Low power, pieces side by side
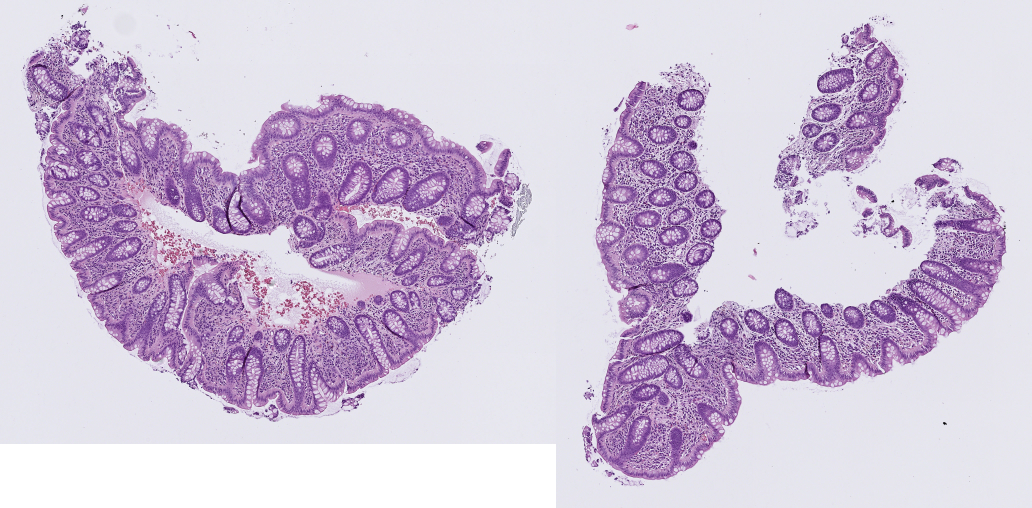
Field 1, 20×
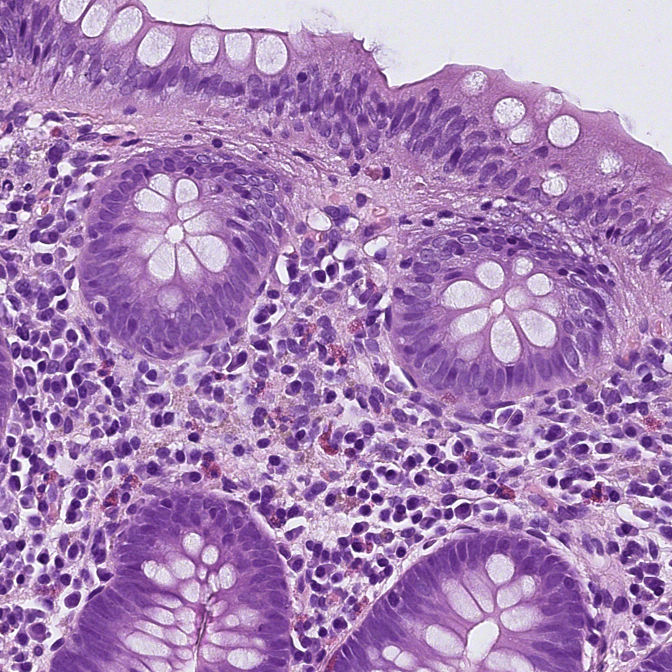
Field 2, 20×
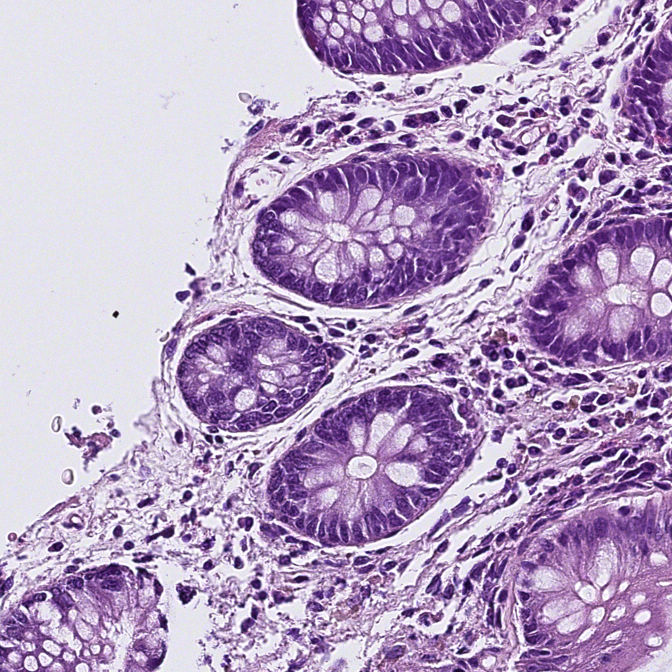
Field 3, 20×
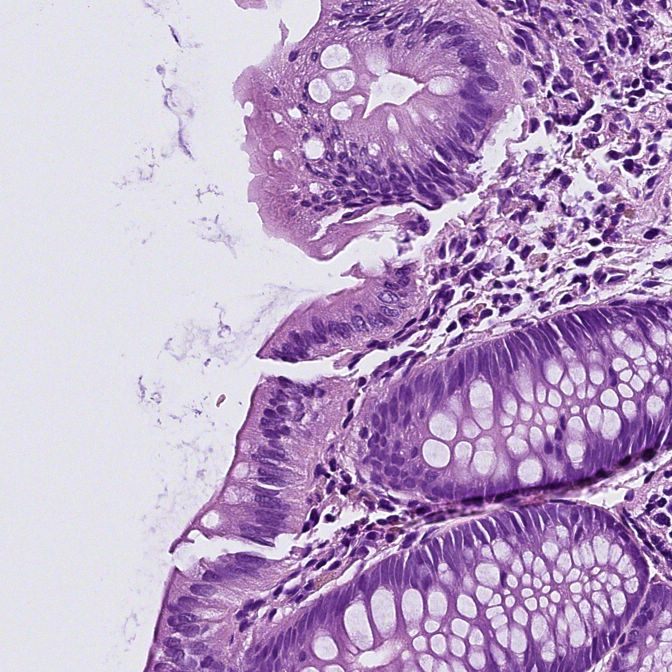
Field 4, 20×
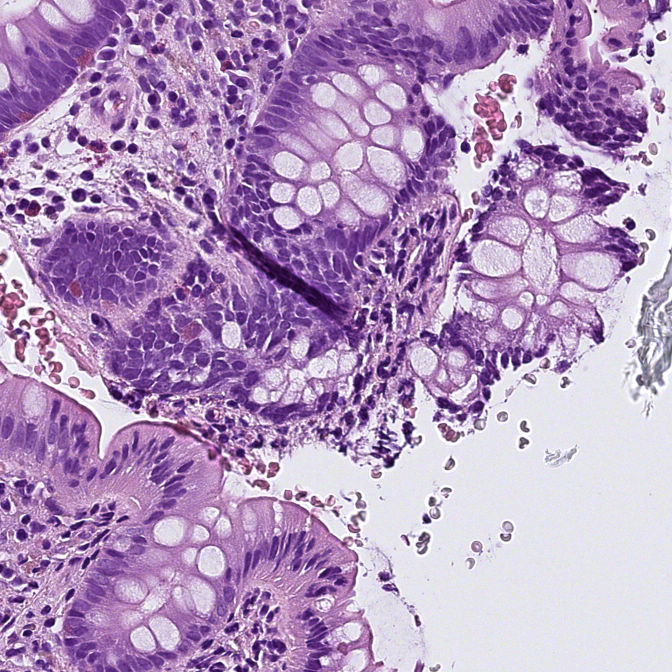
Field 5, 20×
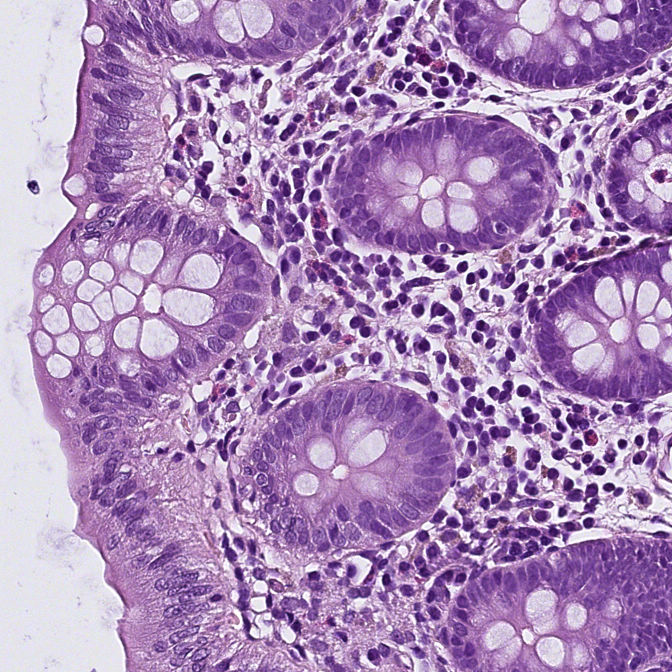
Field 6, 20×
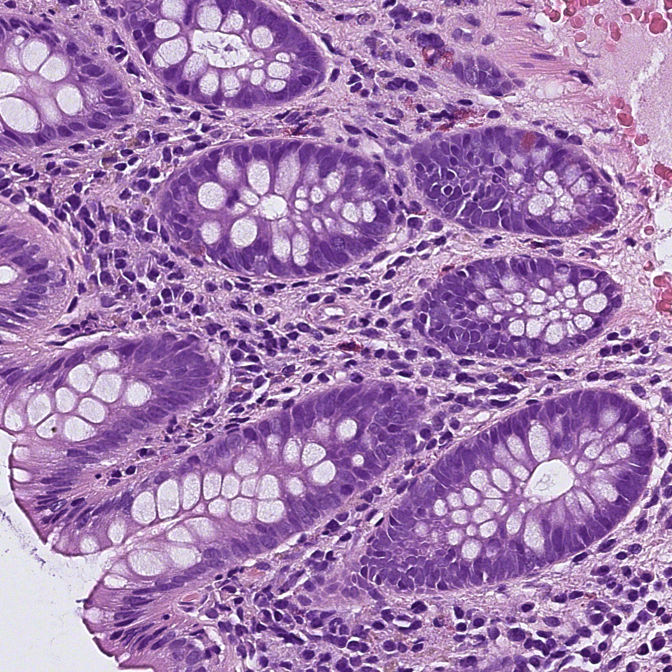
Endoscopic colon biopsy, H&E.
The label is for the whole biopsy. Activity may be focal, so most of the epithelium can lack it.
No active colitis: no neutrophils within the epithelium.